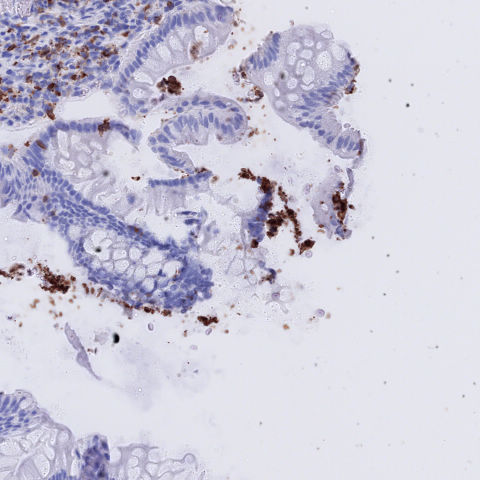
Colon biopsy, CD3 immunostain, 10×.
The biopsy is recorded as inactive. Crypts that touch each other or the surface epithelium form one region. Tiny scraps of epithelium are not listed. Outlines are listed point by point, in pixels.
Epithelium:
249,116 235,101 213,98 209,109 167,119 149,138 173,176 152,178 144,191 155,207 164,203 182,219 187,232 181,241 160,239 145,222 128,218 144,202 139,193 126,188 120,199 104,201 116,192 117,179 101,165 113,140 135,147 142,137 110,118 58,121 20,149 0,145 0,207 11,208 16,221 38,222 57,233 92,283 130,302 185,313 212,297 214,271 199,256 221,234 205,209 192,210 186,201 209,193 219,177 175,148 200,147 212,137 233,143 247,130
230,6 211,2 174,14 136,45 111,87 125,116 146,111 160,77 218,49 233,26
272,32 239,66 238,75 265,91 274,110 291,125 306,130 352,167 360,167 366,155 365,141 336,114 358,69 352,53 341,43 342,56 337,58 333,39 325,31 295,27
244,173 242,176 244,179 256,184 257,204 253,209 243,211 240,214 239,231 233,241 236,249 252,262 257,269 266,270 267,252 262,243 265,239 267,220 273,207 274,189 262,177
0,391 0,479 158,479 148,447 120,447 112,461 106,437 78,439 31,393
Epithelium makes up about 55% of the tissue, in 5 regions, 2 cut by the border.